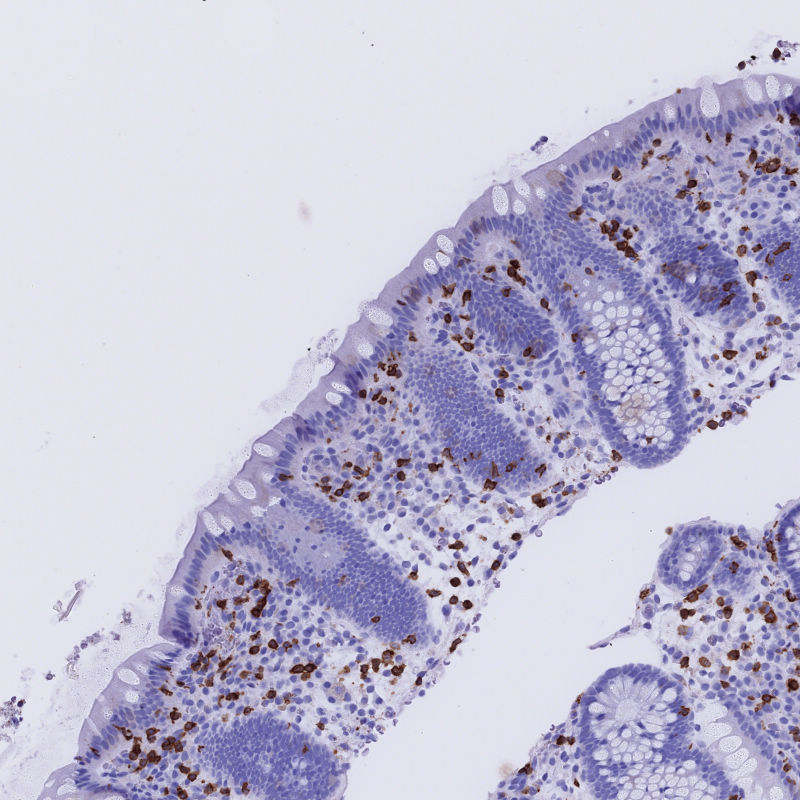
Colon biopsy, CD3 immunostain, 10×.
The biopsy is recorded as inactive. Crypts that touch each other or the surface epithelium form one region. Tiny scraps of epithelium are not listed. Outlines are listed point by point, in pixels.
Epithelium makes up about 55% of the tissue, in 6 regions, 5 cut by the border.
Epithelium:
799,78 753,73 679,89 603,126 518,181 490,186 454,225 436,232 348,326 317,386 252,443 227,489 195,514 194,530 165,585 159,640 112,672 80,728 73,760 51,774 36,799 164,799 107,782 100,771 127,744 165,732 181,718 173,682 197,646 202,596 223,561 257,560 312,604 393,651 422,651 440,642 422,588 354,512 311,489 301,475 305,454 351,429 369,387 389,375 403,381 442,457 471,482 516,494 548,484 550,459 496,404 469,359 428,339 426,317 437,301 455,298 474,330 503,355 542,359 565,334 593,419 612,450 638,470 678,457 690,435 686,352 643,274 600,236 582,193 598,181 619,184 612,207 651,237 665,285 683,311 724,331 743,328 753,310 740,265 718,243 688,228 686,204 658,176 640,173 671,141 683,142 721,170 732,165 734,144 763,125 787,123 799,133; excluding 492,250 502,246 513,250 517,254 525,271 542,286 547,305 545,308 539,307 527,294 499,271 489,258
780,221 756,239 756,259 773,296 799,316 799,227
799,502 785,512 775,536 779,568 790,582 799,607
656,566 658,578 678,591 692,588 705,579 715,587 737,594 748,594 755,585 752,568 727,550 720,531 711,524 696,524 679,530
193,743 202,771 244,799 333,799 343,782 341,760 324,742 270,712 214,720
581,696 577,742 592,799 799,799 791,765 727,693 708,691 693,708 682,682 627,663